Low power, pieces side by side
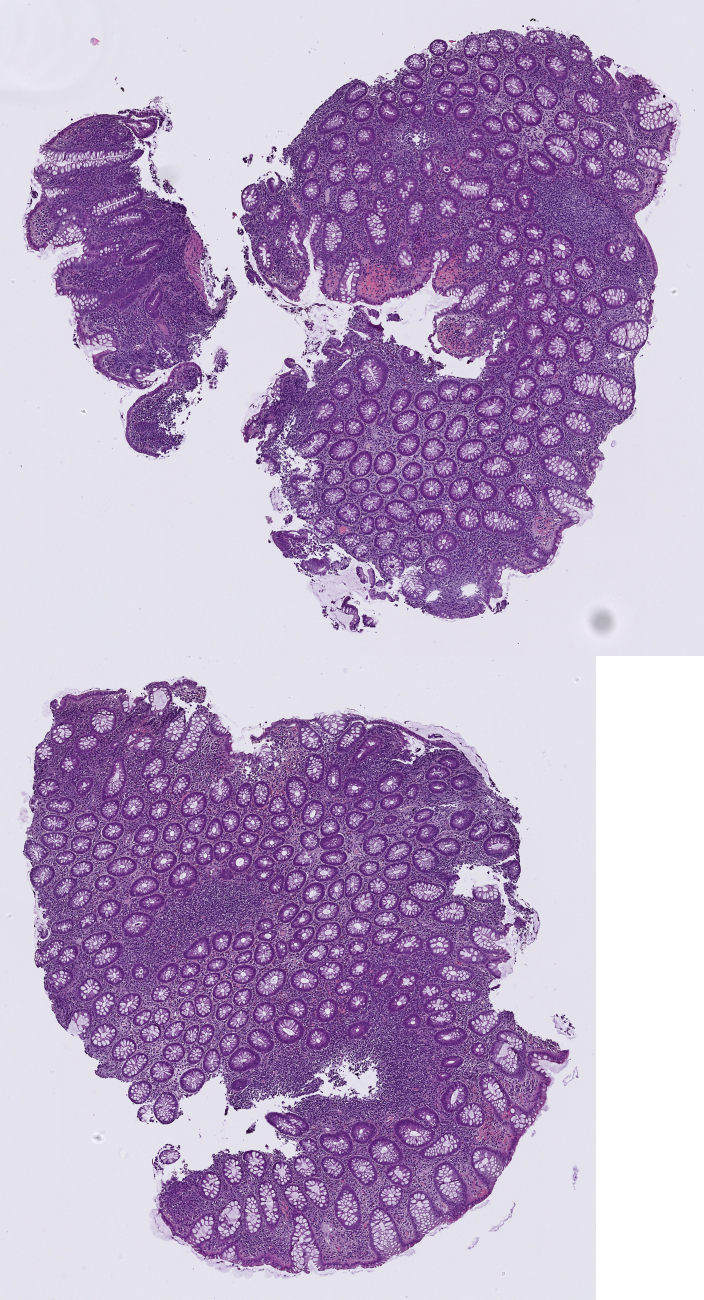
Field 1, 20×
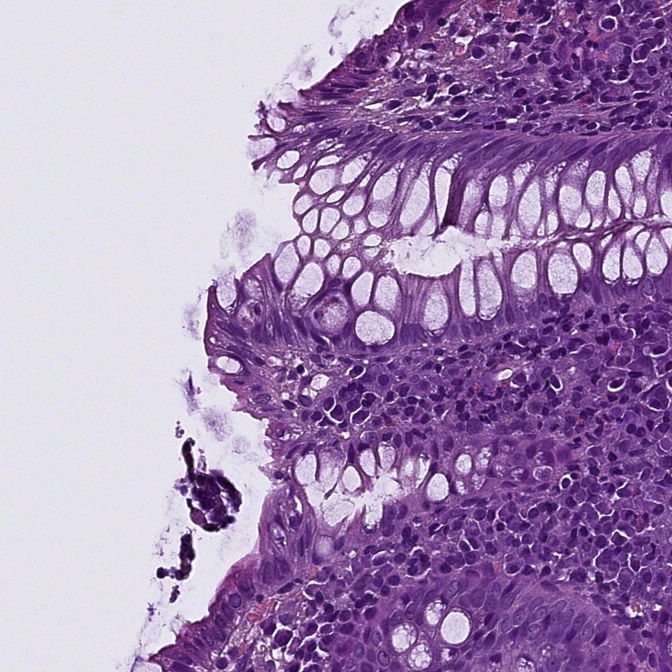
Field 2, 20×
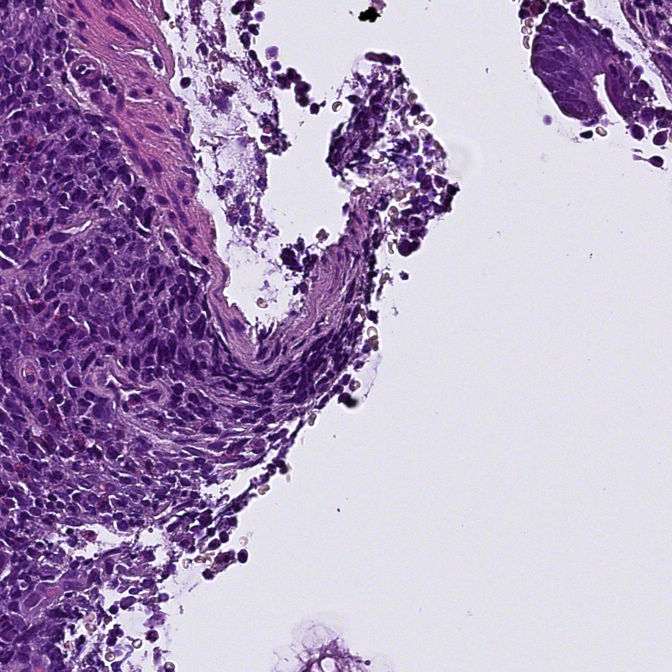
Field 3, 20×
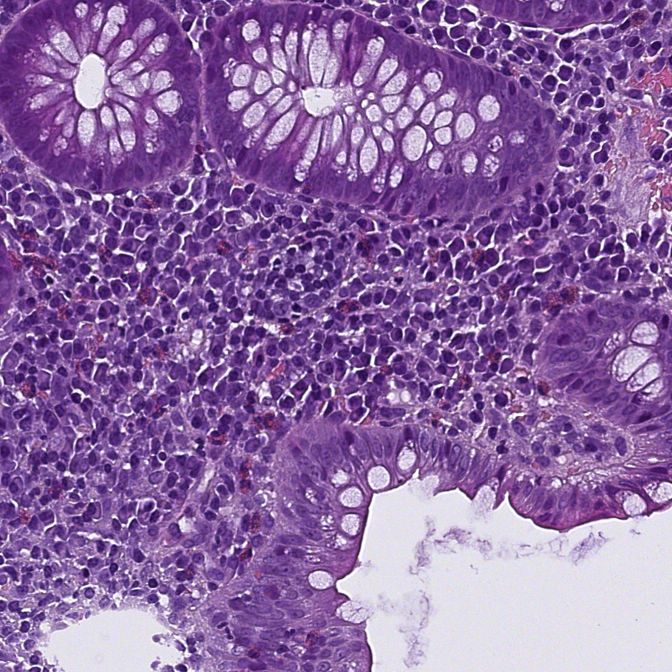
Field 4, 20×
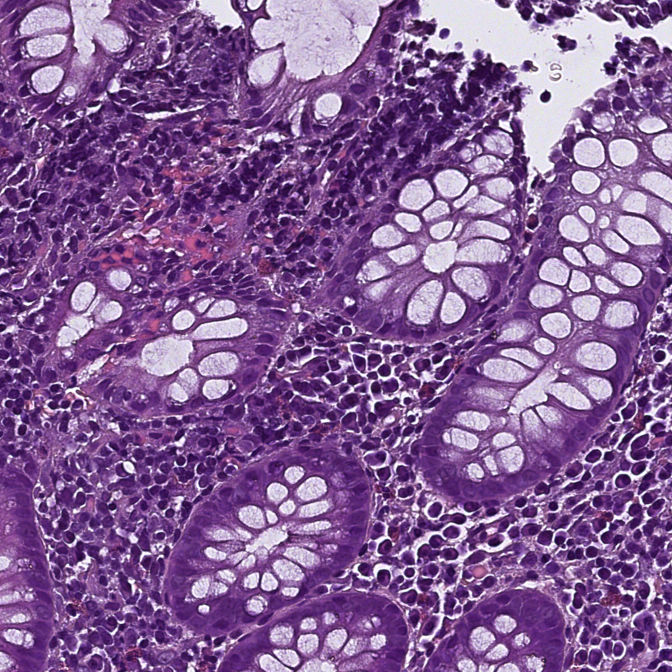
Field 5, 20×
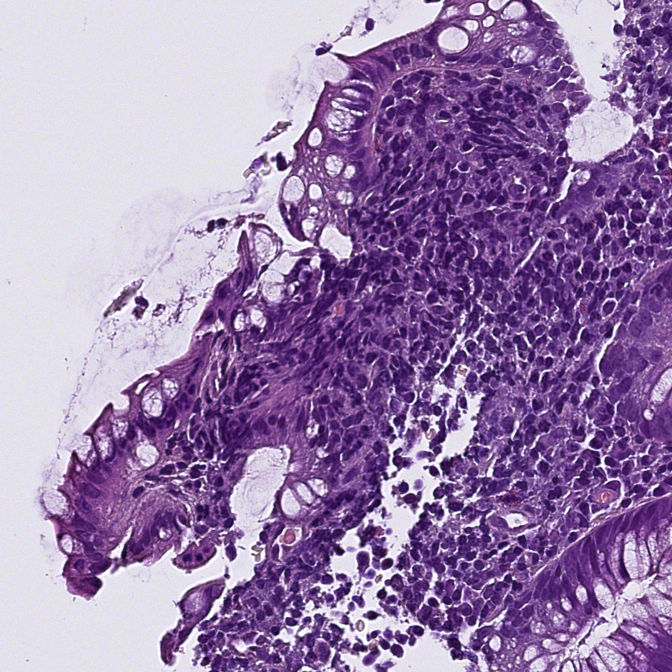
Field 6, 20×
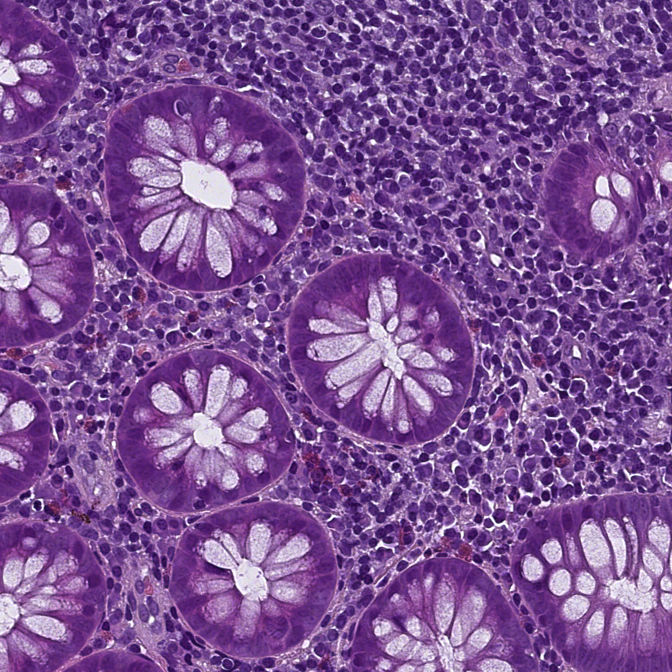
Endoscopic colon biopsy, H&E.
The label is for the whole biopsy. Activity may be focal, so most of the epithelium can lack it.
Colonic mucosa with active inflammation (intraepithelial neutrophils), in inflammatory bowel disease.